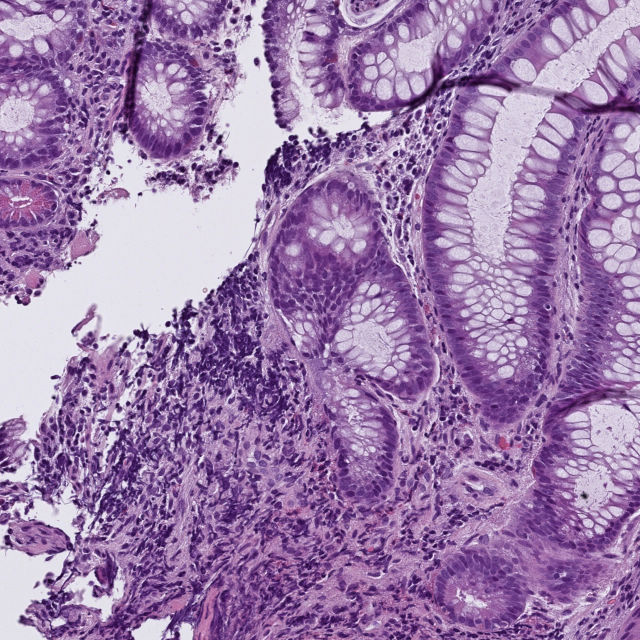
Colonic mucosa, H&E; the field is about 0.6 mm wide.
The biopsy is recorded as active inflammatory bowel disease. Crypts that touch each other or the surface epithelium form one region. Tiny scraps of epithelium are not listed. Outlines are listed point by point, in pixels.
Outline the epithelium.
(86, 0) (0, 0) (3, 169) (38, 168) (62, 152) (70, 97) (61, 76) (89, 28)
(149, 42) (130, 56) (123, 125) (152, 157) (179, 159) (203, 137) (214, 104) (210, 79) (185, 47)
(143, 14) (167, 34) (192, 43) (219, 30) (229, 0) (143, 0)
(278, 125) (289, 131) (301, 116) (292, 78) (293, 48) (302, 79) (320, 107) (363, 113) (411, 110) (428, 101) (443, 78) (470, 56) (492, 29) (504, 0) (414, 0) (351, 51) (344, 71) (340, 0) (269, 0) (261, 29); excluding (429, 37) (431, 44) (430, 53) (428, 56) (429, 66) (420, 71) (408, 71) (404, 66) (401, 65) (400, 62) (400, 45) (414, 45) (418, 40)
(632, 0) (564, 0) (469, 79) (426, 180) (422, 251) (460, 378) (502, 429) (523, 417) (549, 373) (566, 192) (586, 124) (612, 114) (586, 176) (575, 342) (544, 420) (532, 484) (487, 545) (445, 557) (428, 590) (446, 621) (481, 632) (512, 624) (536, 587) (561, 605) (594, 591) (610, 575) (606, 553) (639, 510) (639, 424) (623, 450) (596, 449) (592, 408) (604, 402) (639, 407) (639, 102) (627, 103) (639, 86) (639, 25) (614, 40) (577, 87) (550, 94) (535, 138) (555, 153) (528, 147) (510, 189) (499, 257) (478, 249) (469, 210) (492, 158) (499, 111) (488, 103) (502, 106) (508, 95) (527, 92)
(0, 179) (0, 228) (6, 231) (30, 230) (54, 217) (59, 201) (50, 185) (34, 178)
(342, 169) (309, 187) (272, 234) (269, 293) (307, 369) (338, 486) (348, 500) (373, 505) (393, 487) (396, 421) (375, 388) (417, 397) (437, 366) (411, 285) (392, 259) (382, 207) (364, 177)
(21, 418) (6, 421) (0, 427) (0, 464) (2, 468) (10, 472) (15, 471) (23, 464) (30, 448) (29, 444) (21, 438) (27, 430) (26, 424)
(639, 602) (630, 616) (622, 623) (613, 639) (639, 639)
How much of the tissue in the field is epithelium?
About 45%.